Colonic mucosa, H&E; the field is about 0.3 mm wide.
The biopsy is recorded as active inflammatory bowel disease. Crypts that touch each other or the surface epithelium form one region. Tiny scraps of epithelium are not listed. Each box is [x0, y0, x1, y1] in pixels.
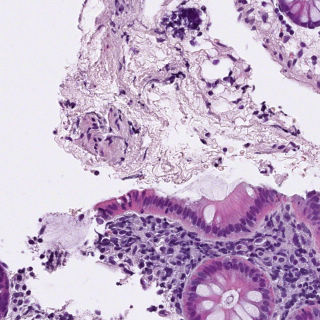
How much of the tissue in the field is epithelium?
About 20%.
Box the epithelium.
[277, 0, 319, 30]
[95, 182, 282, 239]
[291, 190, 319, 253]
[0, 261, 11, 319]
[183, 258, 274, 319]